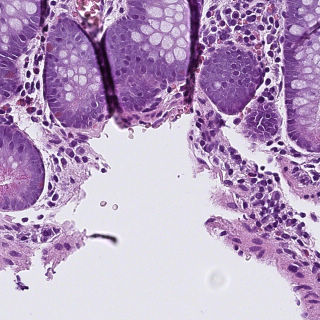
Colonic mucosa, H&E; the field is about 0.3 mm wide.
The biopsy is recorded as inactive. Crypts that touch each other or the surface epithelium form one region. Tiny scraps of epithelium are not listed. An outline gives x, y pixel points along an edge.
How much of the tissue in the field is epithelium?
About 45%.
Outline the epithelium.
(0, 124) (0, 210) (23, 211) (38, 201) (46, 169) (39, 150) (23, 132)
(49, 0) (0, 0) (0, 103) (19, 90) (21, 59) (44, 26)
(204, 0) (126, 0) (125, 13) (104, 32) (60, 18) (48, 36) (42, 76) (54, 116) (67, 127) (91, 129) (115, 114) (143, 109) (183, 81) (202, 56)
(223, 48) (206, 62) (199, 84) (219, 110) (235, 115) (255, 97) (262, 82) (262, 72) (250, 53) (238, 48)
(272, 104) (260, 103) (249, 110) (243, 132) (251, 141) (262, 143) (277, 133) (280, 118)
(285, 0) (286, 130) (297, 146) (319, 154) (319, 0)